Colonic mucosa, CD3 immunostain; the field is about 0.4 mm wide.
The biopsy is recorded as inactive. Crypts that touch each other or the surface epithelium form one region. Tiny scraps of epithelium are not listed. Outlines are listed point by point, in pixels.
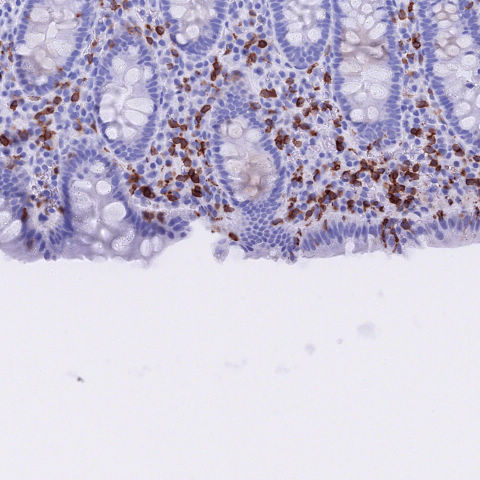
Epithelium:
94,0 25,0 14,61 18,81 28,94 49,93 69,76 90,38
134,22 107,44 95,72 92,101 101,134 117,156 128,162 144,156 163,105 155,53
159,0 165,26 175,46 187,54 202,54 214,47 227,18 228,0
225,81 211,123 211,147 234,222 212,244 218,262 232,247 243,252 244,260 295,263 300,257 375,251 403,256 409,248 425,245 453,248 479,243 479,211 439,213 421,223 332,218 306,228 293,227 284,215 287,169 260,113 248,77 239,69
268,0 286,58 307,67 331,42 343,116 357,137 378,149 391,146 401,129 403,79 394,0
416,0 426,76 450,126 479,152 479,14 472,0
0,161 0,249 19,260 118,257 146,262 186,238 199,218 186,209 136,207 120,165 99,147 82,145 62,163 60,218 51,228 40,229 33,219 28,170
Epithelium makes up about 55% of the tissue, in 7 regions, 6 cut by the border.